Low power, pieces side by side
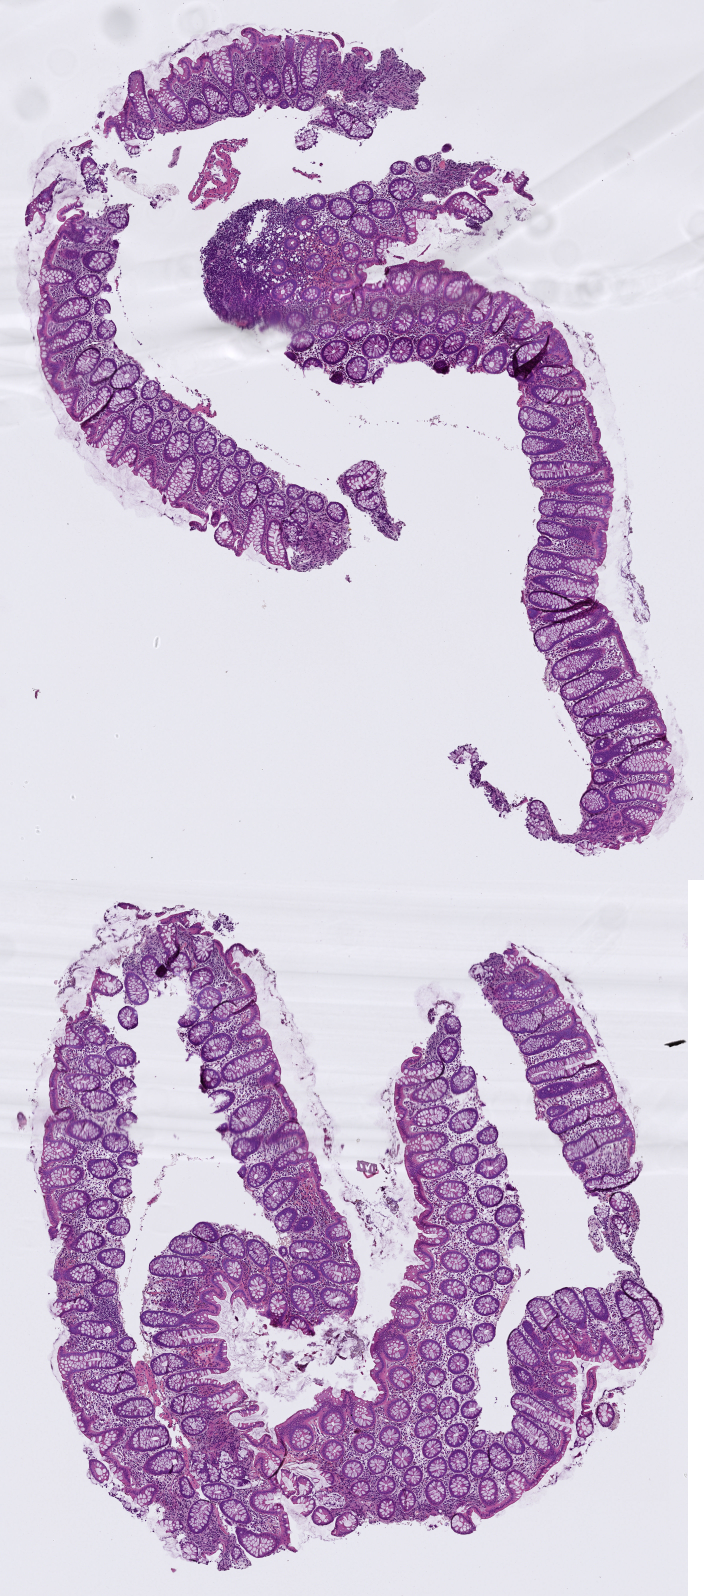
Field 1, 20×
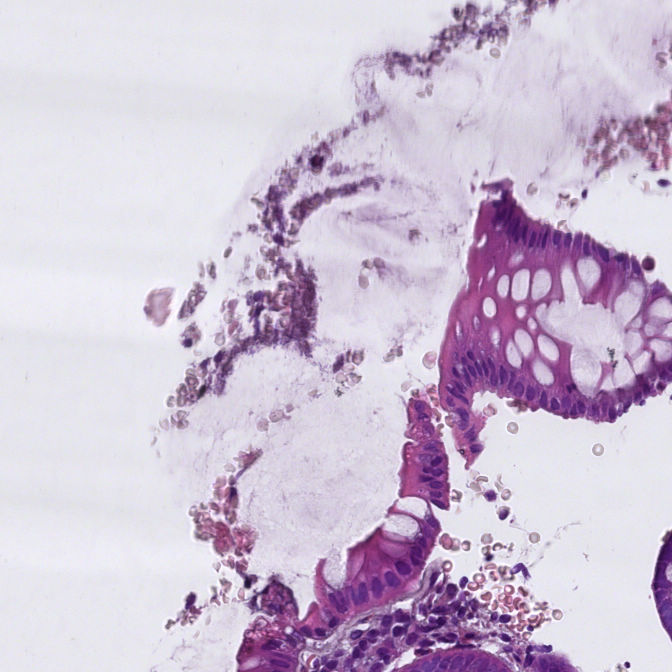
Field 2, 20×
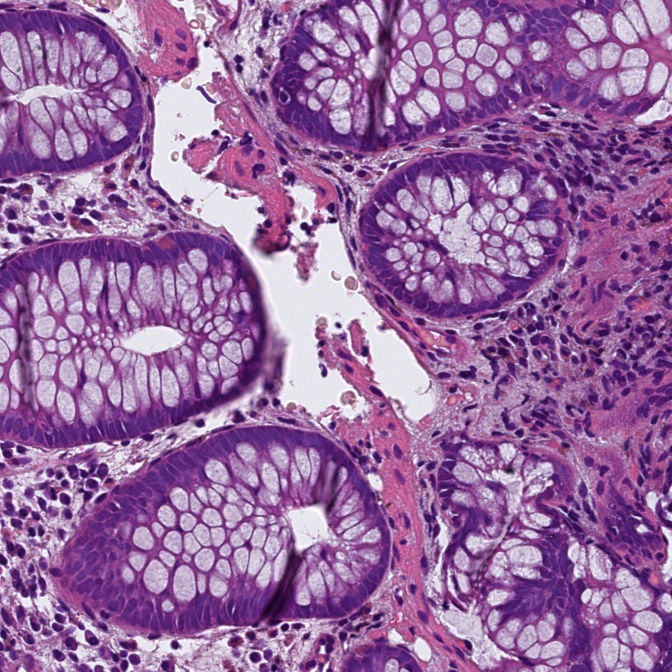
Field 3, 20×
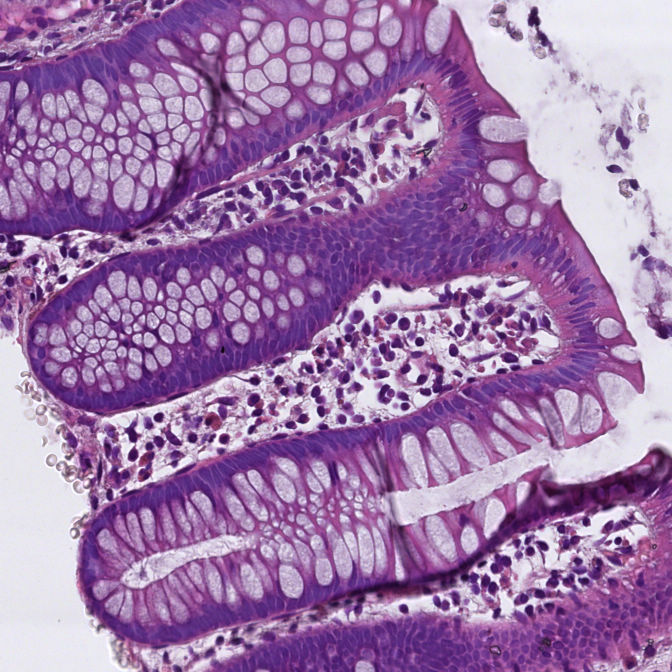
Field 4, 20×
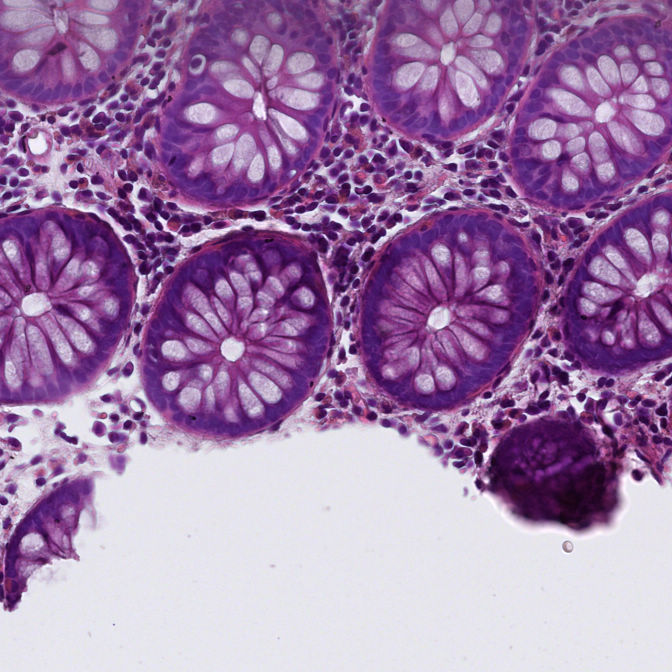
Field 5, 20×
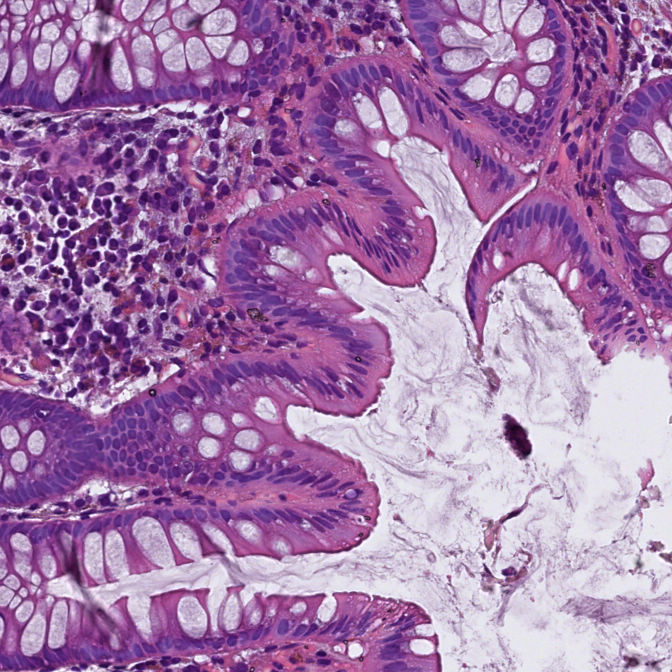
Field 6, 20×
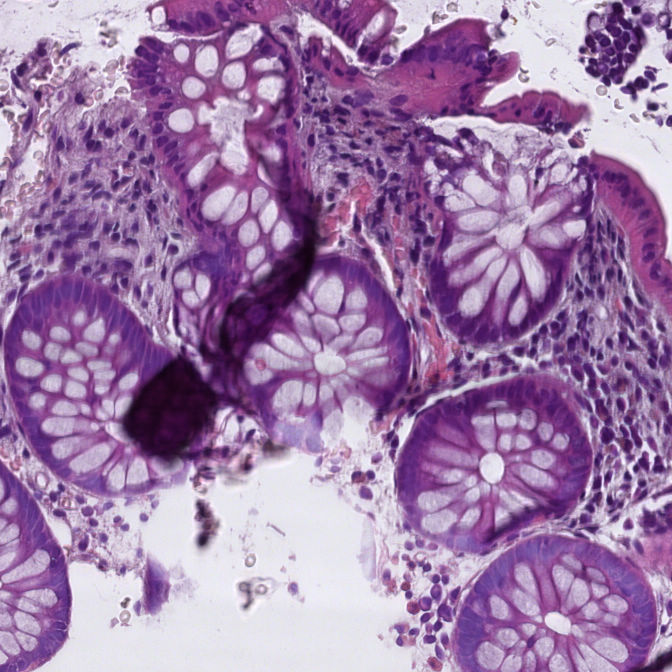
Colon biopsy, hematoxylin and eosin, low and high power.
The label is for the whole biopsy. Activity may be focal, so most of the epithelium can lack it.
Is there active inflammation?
Inactive: the epithelium is free of neutrophils.